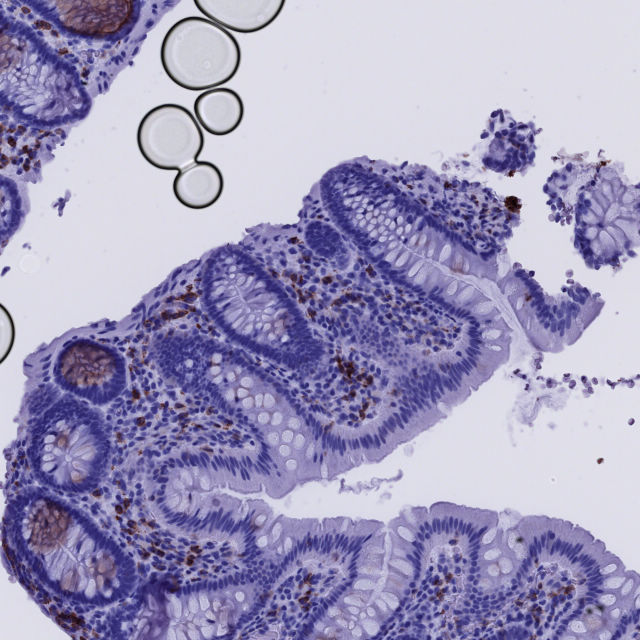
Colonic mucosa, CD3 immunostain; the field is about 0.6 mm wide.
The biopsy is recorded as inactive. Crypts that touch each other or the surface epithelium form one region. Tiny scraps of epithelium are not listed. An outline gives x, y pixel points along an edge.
Epithelium:
0,11 0,108 38,128 83,119 92,101 78,70 24,23
19,0 68,37 87,41 124,36 141,13 141,0
0,174 1,244 8,241 18,230 24,216 24,200 17,184
154,340 149,355 158,372 235,419 257,446 184,451 160,461 147,483 152,505 179,533 233,545 242,567 185,584 152,578 111,616 111,639 229,639 261,619 280,580 308,561 337,565 345,577 293,639 382,639 442,545 459,546 467,558 457,619 493,619 536,566 554,562 574,576 579,595 550,639 621,639 639,631 639,573 568,521 531,516 509,523 492,511 450,502 416,506 389,523 298,519 258,498 279,499 382,460 444,419 505,363 515,325 538,354 579,341 601,311 597,294 581,286 546,293 506,255 465,239 367,164 347,162 323,177 323,203 392,283 463,322 455,351 409,349 388,330 358,319 361,346 390,370 392,383 378,418 349,430 320,420 284,383 213,339 171,331
214,251 202,268 202,303 219,329 292,371 315,373 324,346 282,285 244,251
310,225 306,231 306,240 310,247 326,262 343,264 347,260 347,252 337,233 329,226 321,223
530,147 522,139 511,137 508,140 509,147 504,153 492,147 482,159 482,163 494,172 511,174 523,168 528,162
608,166 595,170 575,210 575,246 593,268 615,266 633,256 639,245 639,192
90,339 67,344 53,367 59,385 75,397 61,392 50,381 42,381 25,394 22,403 30,435 28,455 35,476 69,494 82,494 100,484 108,472 111,451 99,415 77,397 105,404 126,386 126,364 119,352
5,507 5,533 34,574 58,595 102,607 122,600 133,588 132,558 82,510 40,489 18,494
Epithelium makes up about 55% of the tissue, in 10 regions, 5 cut by the border.